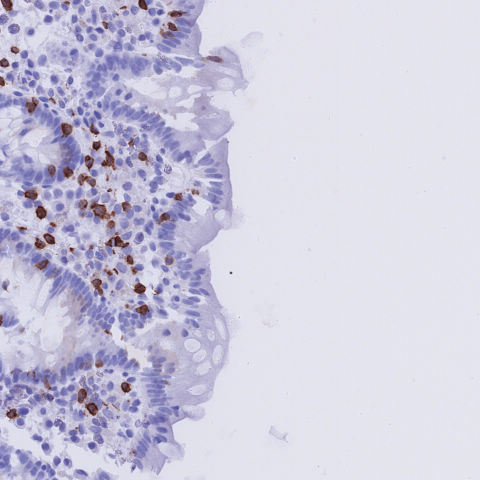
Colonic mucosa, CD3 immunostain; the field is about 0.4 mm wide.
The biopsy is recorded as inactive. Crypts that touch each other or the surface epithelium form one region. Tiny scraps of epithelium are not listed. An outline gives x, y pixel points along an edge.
Epithelium:
0,93 0,179 44,186 69,180 82,161 70,125 33,99
207,0 160,0 167,14 154,53 111,53 91,61 81,78 87,100 113,120 137,126 188,174 156,231 176,280 168,306 183,318 154,325 159,313 147,304 112,306 22,230 0,225 0,271 8,265 14,277 37,281 39,292 45,285 40,312 58,304 69,321 54,349 43,347 38,329 29,353 0,354 0,384 52,388 94,370 137,376 145,409 140,431 121,459 132,473 160,474 184,452 173,427 200,418 197,409 211,397 232,337 206,248 235,215 230,120 213,104 221,70 231,63 200,51 198,20
0,275 0,329 11,340 21,338 26,334 31,322 23,324 20,321 20,311 12,301 12,283
0,433 0,479 61,478 61,475 49,462 36,457 27,450 15,447 6,441
Epithelium makes up about 55% of the tissue, in 4 regions, 4 cut by the border.